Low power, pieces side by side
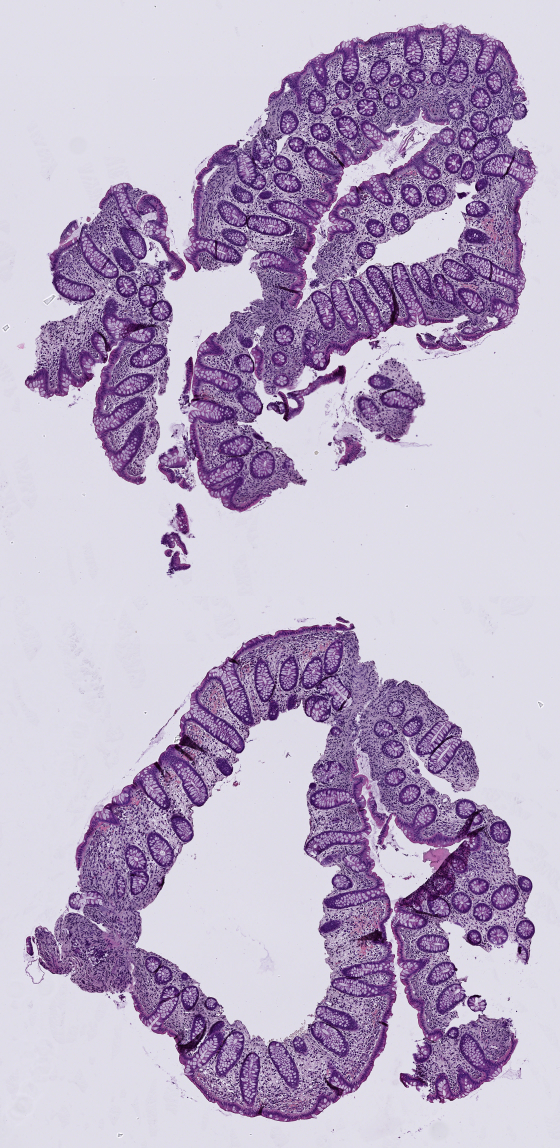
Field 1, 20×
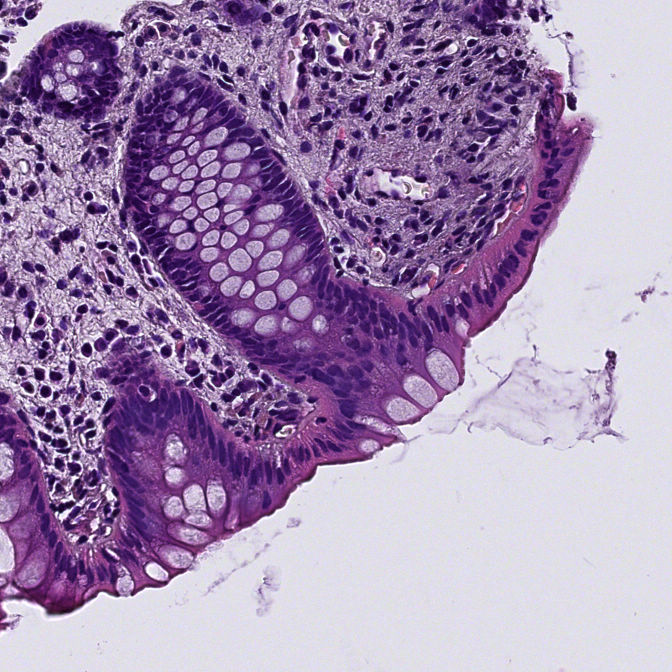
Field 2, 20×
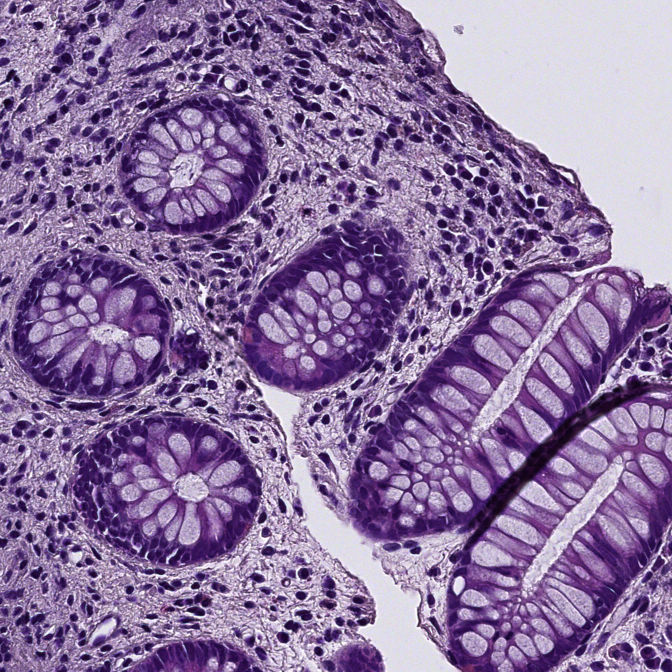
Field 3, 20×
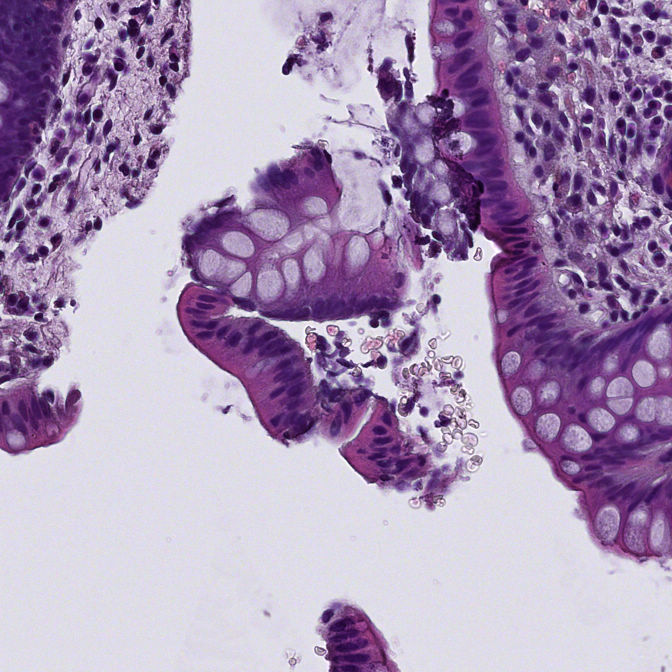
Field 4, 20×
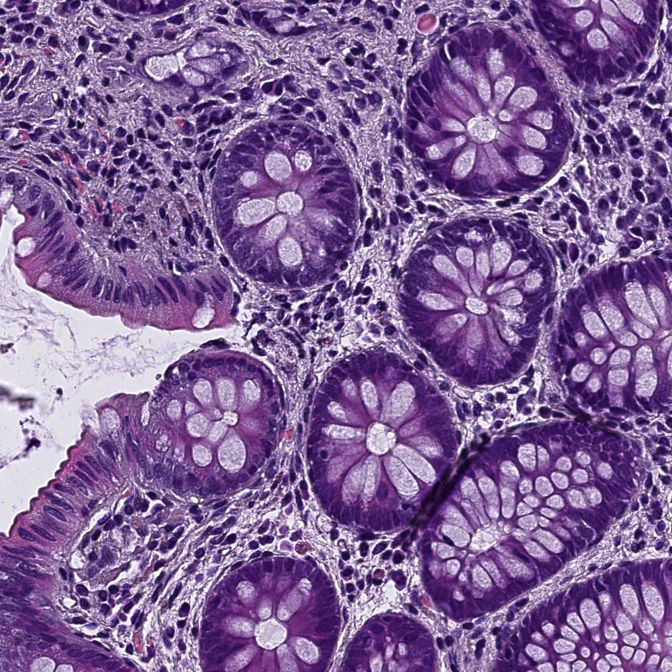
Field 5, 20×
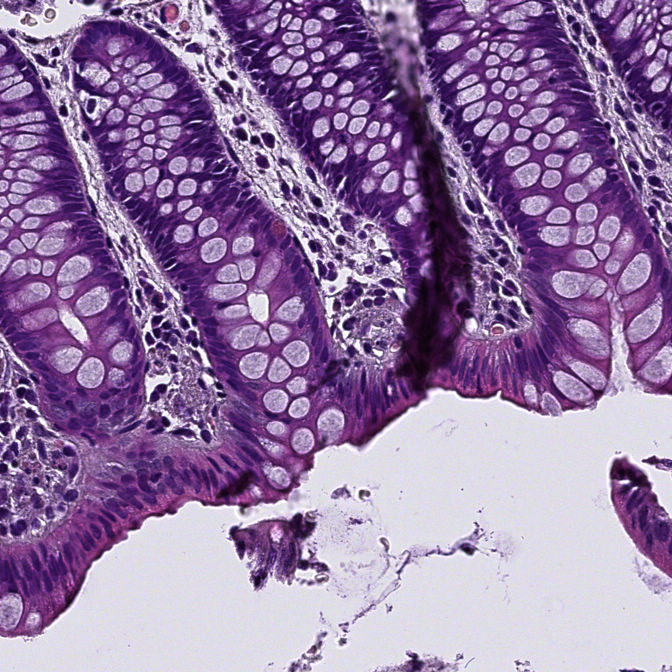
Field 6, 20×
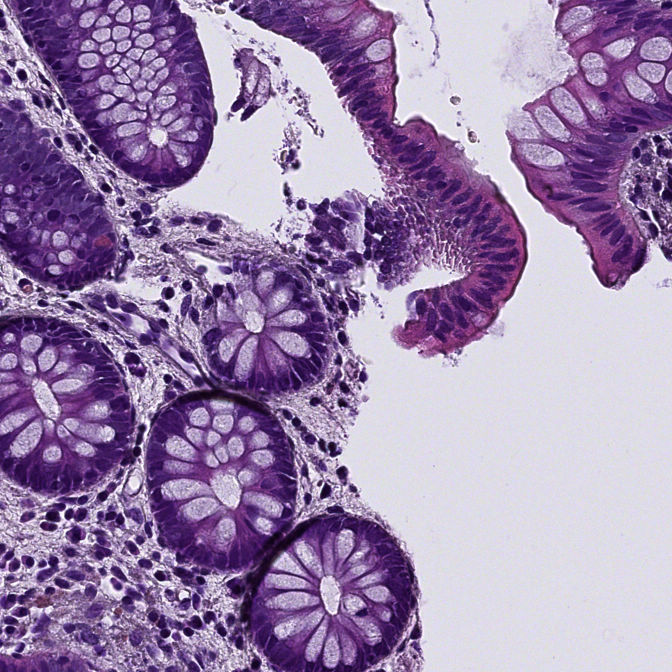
Endoscopic colon biopsy, H&E.
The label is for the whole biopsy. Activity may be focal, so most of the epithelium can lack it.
No active colitis: no neutrophils within the epithelium.